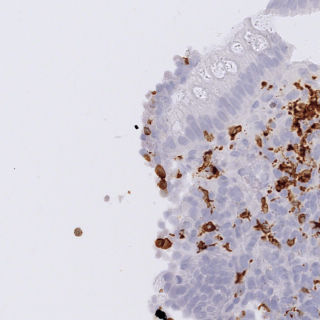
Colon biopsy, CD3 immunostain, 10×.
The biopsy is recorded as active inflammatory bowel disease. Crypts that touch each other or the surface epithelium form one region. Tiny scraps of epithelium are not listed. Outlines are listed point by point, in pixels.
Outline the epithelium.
319,0 270,0 223,45 205,54 187,48 175,55 175,69 164,73 144,103 139,139 155,162 184,153 193,157 208,144 224,142 248,102 282,73 295,48 268,19 319,11
161,277 169,305 186,317 235,319 234,273 218,252 193,256
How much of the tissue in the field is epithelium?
About 35%.